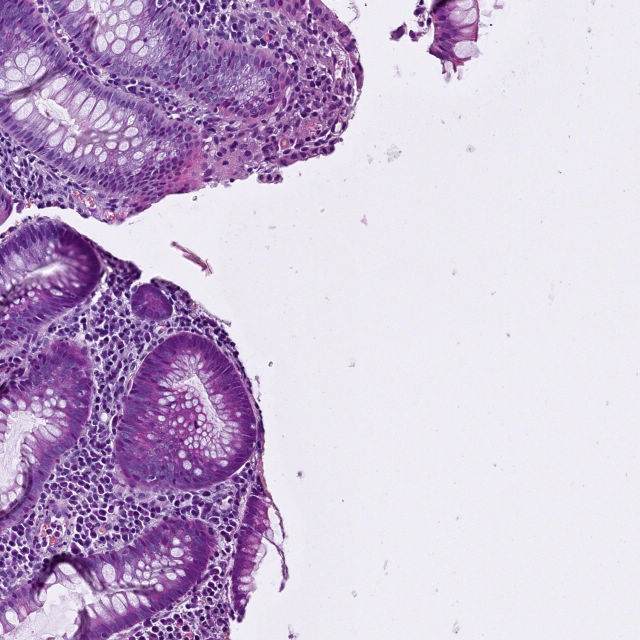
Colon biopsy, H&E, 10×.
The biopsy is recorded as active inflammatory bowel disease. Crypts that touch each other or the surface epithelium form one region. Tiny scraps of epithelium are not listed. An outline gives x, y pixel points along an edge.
Epithelium:
0,0 0,122 83,185 143,207 196,183 197,128 75,65 30,0; excluding 35,99 45,97 54,100 67,110 70,117 75,120 75,123 72,126 64,124 60,119 53,117 49,113 43,115 39,111
47,0 67,34 102,69 149,79 247,124 269,115 289,86 277,59 257,48 208,42 164,0 109,0 100,14 89,0
254,0 263,9 294,21 318,21 327,32 334,35 344,48 352,64 358,89 362,87 364,70 355,37 320,0
477,0 434,1 432,7 434,41 429,49 431,54 443,64 445,61 450,61 453,67 456,67 468,60 466,55 459,54 459,46 473,42 478,37 479,7
88,239 62,222 43,220 0,245 0,343 26,339 92,293 102,267
77,345 54,342 31,361 23,377 0,388 0,452 11,416 33,415 45,421 23,437 12,483 0,490 0,534 35,506 55,465 83,432 94,382 91,362
203,337 169,338 133,380 114,444 120,473 131,485 155,492 205,488 228,478 254,452 257,421 248,392 229,359
135,291 131,300 131,308 136,316 152,322 159,322 171,316 171,300 156,283 143,284
262,482 258,483 247,499 244,518 237,535 234,565 230,572 233,606 240,616 245,615 251,597 250,593 256,589 254,574 262,560 263,549 266,546 262,540 269,541 271,537 269,508 274,501
215,539 198,521 168,519 121,550 57,555 0,603 0,639 14,635 43,609 42,592 76,578 97,600 81,603 71,636 45,639 107,639 178,603 203,580
Epithelium makes up about 55% of the tissue, in 10 regions, 7 cut by the border.